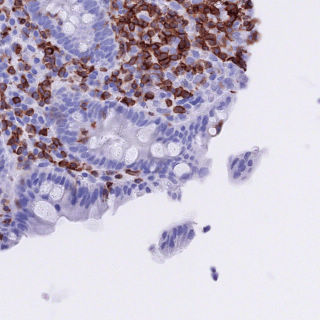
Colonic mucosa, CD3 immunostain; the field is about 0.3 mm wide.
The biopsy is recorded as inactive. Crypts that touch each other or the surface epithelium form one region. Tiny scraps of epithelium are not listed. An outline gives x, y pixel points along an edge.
Epithelium:
0,251 23,237 48,235 61,218 100,219 108,210 116,211 153,189 181,201 182,187 210,172 212,163 205,154 210,140 221,133 235,97 229,95 189,123 174,125 138,109 92,100 78,90 57,92 43,120 60,140 98,168 140,175 145,182 81,183 56,171 27,173 17,183 13,206 0,216
24,0 44,34 85,63 110,65 118,59 117,39 97,0
194,222 187,220 164,230 158,242 152,243 147,250 151,255 159,255 160,262 181,252 195,237
261,150 254,147 250,151 231,155 228,158 227,170 231,183 241,184 250,178 263,154
Epithelium makes up about 45% of the tissue, in 4 regions, 2 cut by the border.